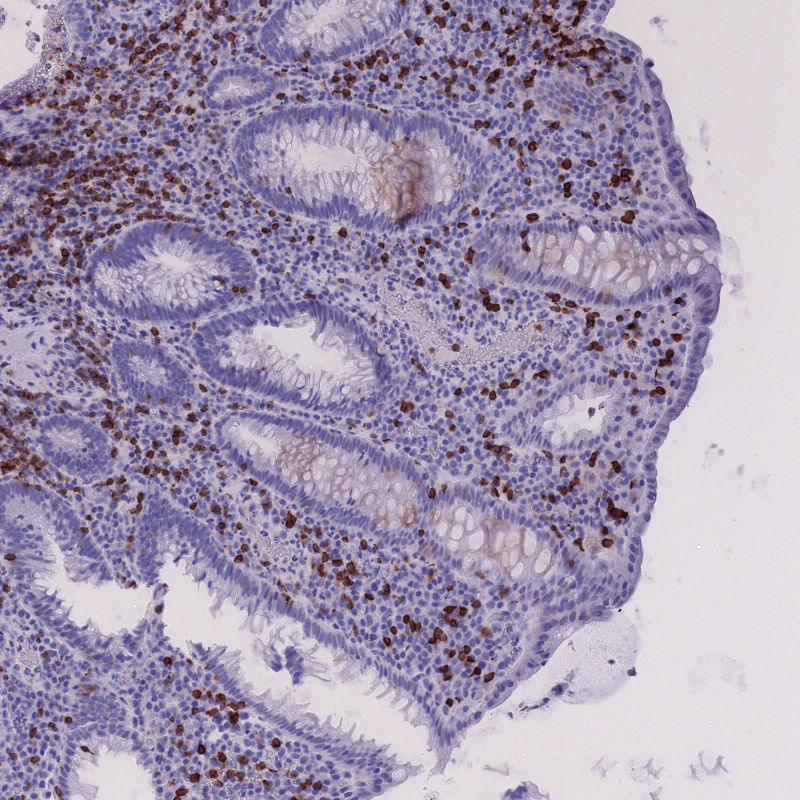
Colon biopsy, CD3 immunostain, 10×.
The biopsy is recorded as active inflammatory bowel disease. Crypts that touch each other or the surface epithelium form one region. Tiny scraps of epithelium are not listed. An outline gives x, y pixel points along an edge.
Epithelium:
(55, 0) (73, 39) (80, 44) (87, 42) (91, 35) (91, 22) (84, 1)
(650, 56) (640, 67) (665, 175) (694, 219) (647, 227) (604, 217) (498, 220) (474, 236) (466, 253) (477, 273) (554, 291) (597, 309) (644, 307) (676, 295) (691, 300) (694, 330) (685, 369) (647, 442) (644, 505) (623, 550) (592, 557) (498, 497) (466, 482) (440, 482) (405, 456) (314, 423) (246, 410) (227, 414) (214, 428) (216, 443) (240, 471) (308, 513) (358, 530) (384, 547) (410, 551) (532, 611) (521, 659) (482, 705) (446, 718) (417, 681) (314, 621) (302, 605) (230, 559) (207, 526) (166, 500) (150, 501) (138, 524) (136, 564) (146, 585) (160, 580) (158, 571) (171, 554) (176, 566) (184, 561) (182, 574) (213, 598) (213, 613) (230, 604) (244, 614) (243, 627) (260, 633) (263, 621) (268, 625) (275, 616) (301, 622) (302, 638) (317, 641) (307, 651) (295, 647) (292, 635) (293, 644) (282, 652) (258, 637) (251, 651) (301, 686) (309, 678) (331, 681) (317, 675) (328, 666) (313, 656) (320, 647) (329, 648) (335, 666) (345, 663) (338, 673) (342, 683) (368, 677) (370, 693) (388, 699) (412, 726) (425, 729) (441, 770) (469, 730) (545, 667) (567, 639) (608, 622) (633, 595) (642, 575) (642, 538) (655, 508) (658, 452) (705, 370) (723, 288) (721, 236) (697, 206) (685, 151)
(203, 101) (217, 112) (238, 111) (271, 97) (280, 89) (281, 82) (258, 64) (228, 64) (213, 76) (204, 91)
(232, 142) (240, 178) (278, 210) (388, 233) (440, 222) (477, 201) (502, 163) (435, 116) (349, 104) (268, 112); excluding (301, 152) (310, 145) (320, 146) (331, 151) (342, 149) (358, 159) (359, 163) (354, 167) (342, 167) (332, 170) (318, 167) (310, 169) (303, 162)
(259, 41) (278, 62) (334, 63) (397, 31) (411, 0) (285, 0)
(536, 85) (533, 100) (538, 109) (564, 122) (594, 125) (610, 109) (606, 90) (588, 78) (559, 74)
(600, 0) (594, 14) (594, 19) (590, 26) (591, 31) (608, 41) (631, 50) (636, 54) (642, 54) (641, 48) (634, 41) (616, 31) (606, 28) (603, 25) (603, 22) (617, 0)
(85, 274) (89, 291) (103, 308) (151, 324) (197, 320) (244, 297) (256, 284) (254, 266) (240, 248) (199, 227) (171, 221) (142, 224) (102, 246)
(112, 348) (120, 384) (138, 401) (153, 406) (183, 407) (196, 398) (197, 389) (190, 376) (163, 348) (132, 340) (118, 342)
(193, 337) (199, 365) (218, 382) (320, 413) (370, 415) (393, 384) (392, 368) (365, 327) (317, 300) (254, 304) (208, 322); excluding (255, 330) (260, 326) (273, 328) (310, 326) (312, 339) (320, 341) (329, 348) (340, 350) (343, 353) (342, 361) (347, 368) (337, 378) (324, 374) (318, 377) (288, 361) (272, 347) (259, 342) (254, 335)
(631, 394) (611, 374) (585, 372) (524, 405) (504, 424) (503, 435) (517, 453) (588, 453) (620, 434); excluding (560, 419) (577, 413) (583, 413) (589, 419) (592, 419) (597, 414) (600, 415) (599, 424) (596, 428) (577, 424) (566, 428) (560, 423)
(0, 485) (3, 558) (24, 601) (40, 621) (92, 662) (109, 670) (133, 664) (141, 654) (146, 616) (131, 631) (105, 633) (89, 619) (77, 623) (72, 608) (46, 584) (55, 575) (97, 587) (112, 580) (85, 525) (62, 499) (24, 480)
(39, 425) (37, 441) (42, 453) (71, 474) (82, 478) (103, 474) (116, 457) (117, 450) (107, 435) (81, 418) (55, 415)
(97, 683) (82, 683) (72, 703) (55, 799) (95, 799) (97, 788) (84, 782) (80, 772) (87, 765) (96, 765) (103, 751) (129, 755) (151, 773) (156, 769) (148, 747) (131, 727) (125, 708) (114, 694)
(188, 643) (191, 654) (239, 707) (351, 770) (361, 785) (349, 799) (374, 799) (417, 774) (415, 765) (400, 761) (386, 744) (356, 737) (353, 729) (345, 730) (330, 717) (322, 719) (287, 695) (275, 698) (269, 690) (257, 692) (242, 672) (238, 651) (222, 644)
(502, 799) (549, 799) (549, 797) (536, 784) (529, 781) (525, 781) (516, 787) (509, 789)
Epithelium makes up about 35% of the tissue, in 16 regions, 7 cut by the border.